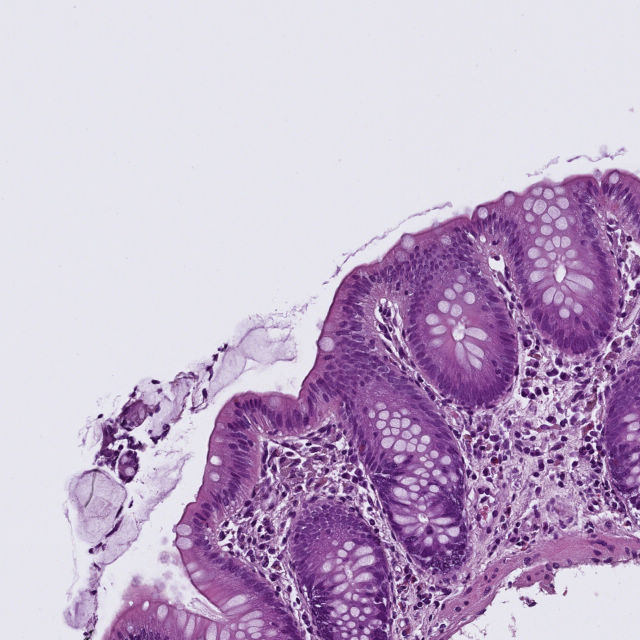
Colon biopsy, H&E, 10×.
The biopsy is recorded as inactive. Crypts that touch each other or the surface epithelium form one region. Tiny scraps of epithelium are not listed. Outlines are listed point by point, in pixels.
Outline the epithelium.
639,178 609,169 545,179 406,233 357,266 335,293 299,392 244,392 215,420 202,483 173,544 185,576 219,616 143,588 127,594 103,639 306,639 270,585 219,545 217,531 258,479 262,438 294,437 326,420 356,447 406,551 439,575 461,572 472,554 462,455 432,403 387,356 377,309 398,306 410,352 443,395 469,409 495,405 511,390 519,347 491,254 503,258 553,347 572,357 597,349 619,300 603,214 639,247
639,356 621,371 612,386 603,429 609,475 615,488 638,509
158,404 150,407 141,399 129,400 115,419 109,419 100,427 101,447 94,456 94,460 99,467 107,465 112,470 117,468 118,477 124,484 134,478 139,469 137,451 145,448 145,445 140,441 136,442 129,432 135,426 140,425 147,415 157,412 160,408
306,505 290,528 289,551 320,638 393,639 382,542 340,503
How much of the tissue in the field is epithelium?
About 55%.